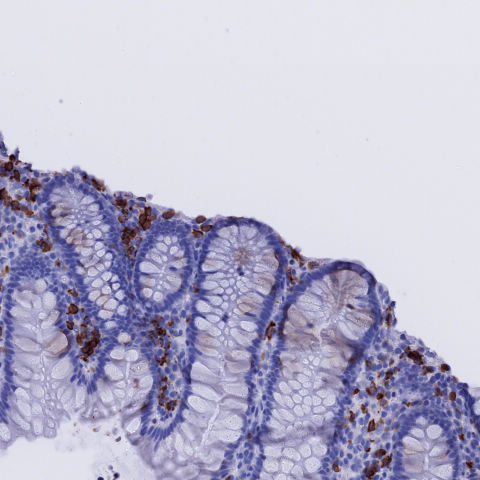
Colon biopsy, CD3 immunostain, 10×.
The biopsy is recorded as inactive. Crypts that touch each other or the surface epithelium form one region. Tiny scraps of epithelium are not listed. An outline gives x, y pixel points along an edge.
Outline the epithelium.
57,175 42,189 42,218 103,346 86,373 59,266 37,252 15,260 3,296 0,449 20,439 55,440 73,418 81,425 117,418 155,479 226,479 256,410 262,344 288,268 282,239 249,217 208,228 187,318 182,396 162,426 155,405 165,376 141,313 163,315 183,297 193,272 192,232 177,219 155,222 131,263 99,193 70,173
363,265 335,261 309,272 282,306 250,479 333,478 354,383 382,325 377,281
443,410 427,405 403,417 394,438 393,467 388,479 461,479 461,453
464,384 461,387 461,393 465,399 465,407 479,436 479,386
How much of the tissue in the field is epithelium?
About 70%.